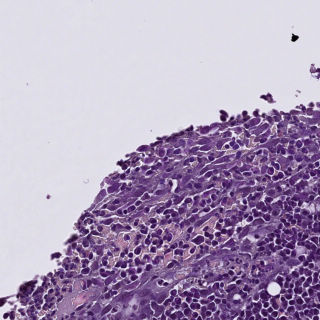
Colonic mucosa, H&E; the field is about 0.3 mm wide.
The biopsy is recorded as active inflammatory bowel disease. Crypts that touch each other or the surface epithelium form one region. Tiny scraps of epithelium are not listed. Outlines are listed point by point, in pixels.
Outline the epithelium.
There is no epithelium in this field.